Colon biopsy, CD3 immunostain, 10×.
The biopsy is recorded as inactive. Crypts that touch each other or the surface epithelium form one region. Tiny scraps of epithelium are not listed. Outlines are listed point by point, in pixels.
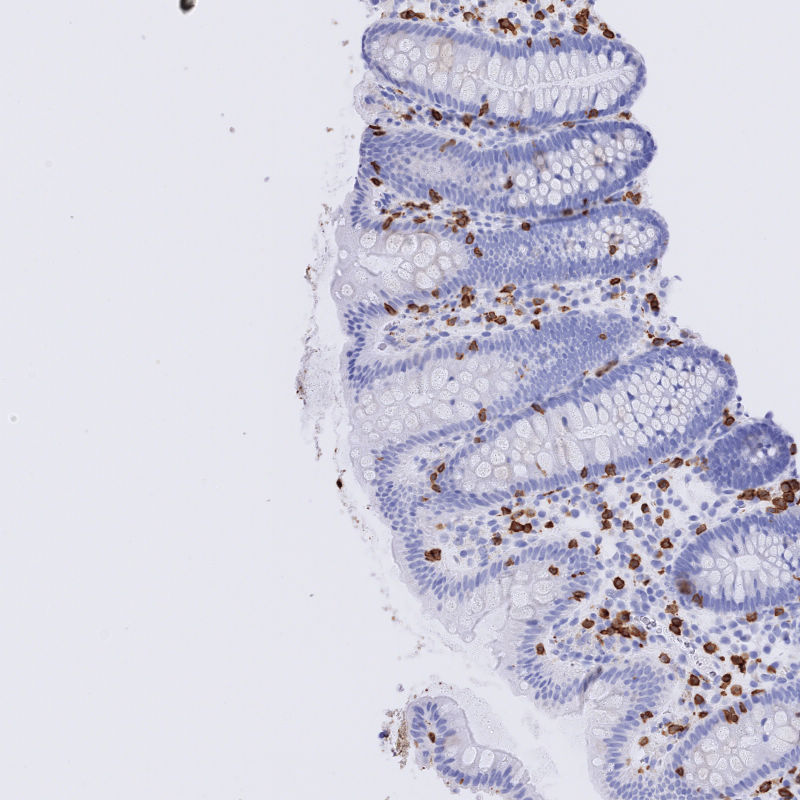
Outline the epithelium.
377,22 361,56 396,88 498,126 565,127 492,148 400,128 384,113 366,127 353,189 332,218 329,284 348,338 339,371 355,479 423,613 469,643 504,606 488,644 512,692 555,718 591,706 585,744 603,799 739,799 799,766 799,678 730,701 660,770 634,766 632,744 660,716 676,675 647,656 573,672 544,642 600,590 599,550 574,537 531,538 461,572 438,545 468,514 646,470 694,446 736,397 731,358 676,342 623,362 641,330 612,309 404,356 377,350 385,324 423,305 633,278 659,264 665,219 631,201 607,203 655,157 642,125 604,119 639,97 645,64 611,34 507,43 423,21; excluding 481,431 479,435 459,449 451,458 444,461 427,474 414,474 410,471 409,466 418,453 430,449 433,446 451,438 476,430; excluding 359,254 363,253 366,258 372,255 383,257 389,262 398,257 400,257 403,260 397,267 392,269 391,278 386,279 385,273 383,271 374,273 367,267 362,265 360,263; excluding 374,202 380,191 389,190 408,202 425,202 433,206 449,204 482,214 514,218 522,221 523,225 514,229 474,232 450,222 428,220 419,216 411,219 382,216 376,212; excluding 479,77 481,74 488,74 489,63 494,58 497,58 500,67 511,72 515,79 518,77 518,65 520,62 525,64 527,72 538,67 537,53 542,55 544,71 556,69 562,75 569,71 574,57 578,59 576,68 577,75 580,77 584,74 608,72 614,69 621,70 621,73 616,78 605,83 597,83 578,89 572,88 561,113 558,113 556,110 557,105 561,101 560,96 554,97 550,103 540,108 537,106 534,94 526,89 519,91 518,101 511,98 508,101 508,109 505,112 499,113 499,101 493,97 493,89 491,87 484,89
799,508 748,513 700,535 675,561 672,585 681,601 715,614 755,617 799,600
788,436 768,418 741,427 711,449 706,476 717,488 743,492 772,482 790,464 793,447
405,708 400,744 413,746 420,763 433,767 448,785 503,799 545,799 514,754 476,742 465,710 452,696 423,695
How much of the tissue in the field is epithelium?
About 70%.